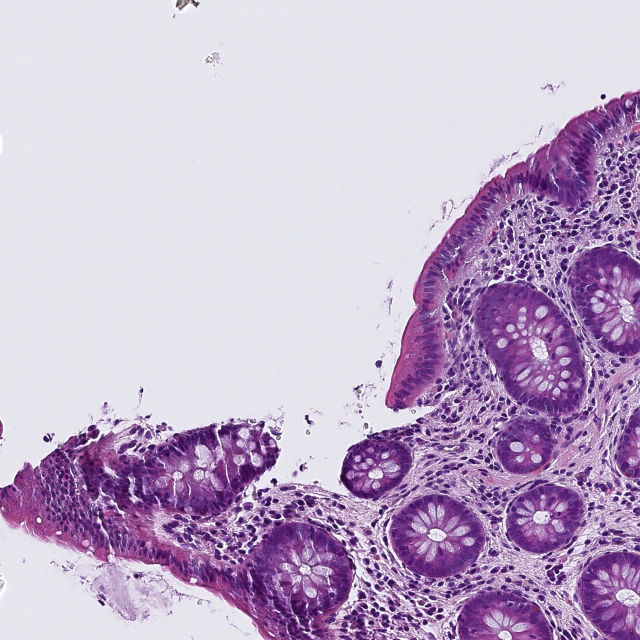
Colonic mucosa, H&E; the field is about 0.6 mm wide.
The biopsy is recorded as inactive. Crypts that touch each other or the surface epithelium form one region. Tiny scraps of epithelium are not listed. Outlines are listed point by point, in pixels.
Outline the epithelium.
639,90 573,119 551,143 477,193 429,257 415,284 415,309 405,328 385,398 388,408 396,413 410,408 439,375 446,357 441,321 444,295 471,265 500,213 526,195 550,198 570,208 585,202 595,183 598,154 609,141 639,123
587,251 576,261 569,282 577,314 601,347 622,357 636,355 639,264 610,247
491,288 478,302 475,327 508,393 550,416 574,412 588,376 566,316 527,285
354,579 344,547 305,523 276,527 239,564 156,534 158,514 219,514 274,466 276,442 248,424 193,429 159,445 133,439 116,449 113,433 91,425 0,487 0,512 9,522 104,562 158,565 224,598 268,639 337,639 330,615 347,600
402,443 373,437 352,448 340,473 346,489 356,497 374,501 399,486 413,463 409,449
432,493 415,499 393,518 390,538 410,570 442,578 476,560 486,536 479,518 465,504
518,418 500,434 497,455 508,471 527,476 537,473 549,463 555,442 549,427 543,422
575,491 542,485 522,494 507,518 510,537 535,555 560,549 573,538 585,513 584,503
639,410 631,417 616,450 619,468 632,479 639,478
458,619 460,639 554,639 539,608 513,591 476,595
601,555 586,568 578,584 582,610 608,638 639,639 639,555 627,551
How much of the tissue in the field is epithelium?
About 50%.